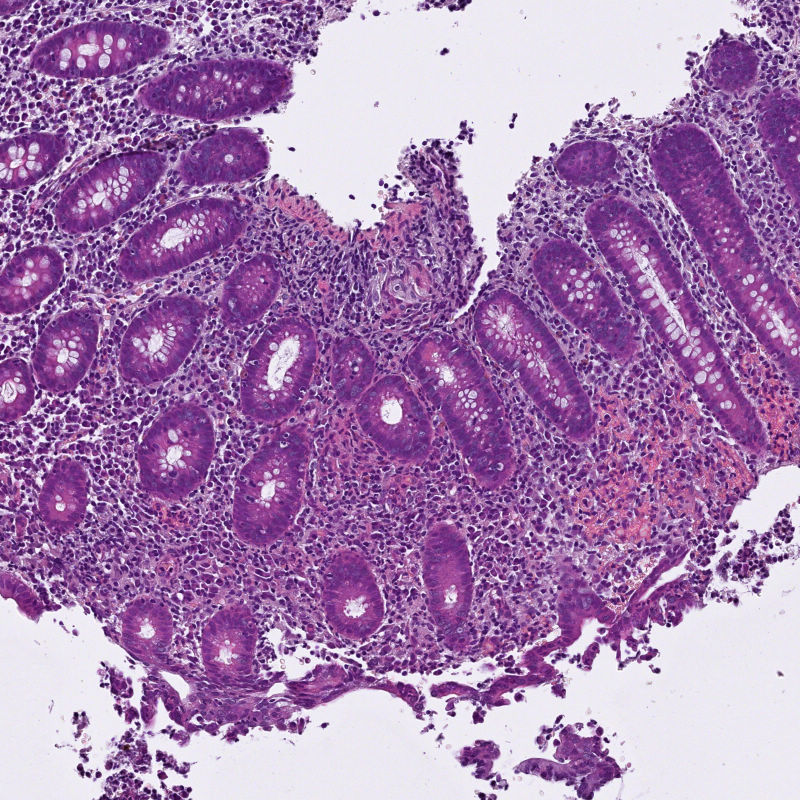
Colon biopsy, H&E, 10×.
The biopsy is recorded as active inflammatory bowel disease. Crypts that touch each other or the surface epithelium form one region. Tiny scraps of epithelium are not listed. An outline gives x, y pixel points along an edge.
Epithelium makes up about 35% of the tissue, in 30 regions, 7 cut by the border.
Epithelium:
32,64 44,74 66,80 107,78 158,56 168,46 169,36 147,24 82,23 43,43
292,79 283,65 262,59 207,60 161,76 141,96 154,111 216,122 279,101
671,128 654,149 656,178 738,314 799,396 799,308 764,259 710,138 691,125
732,41 712,53 708,70 722,89 740,91 754,83 759,62 748,45
778,91 764,100 759,128 777,173 799,209 799,99
55,250 48,246 30,247 5,268 0,276 1,312 12,315 30,310 59,286 64,265
64,137 32,132 6,140 0,145 0,189 17,191 35,185 52,173 66,153
164,158 153,151 136,150 99,162 62,195 56,220 74,234 117,220 155,187 165,171
240,211 225,199 201,197 182,202 156,217 129,241 119,259 119,269 127,278 142,282 186,267 237,239 245,227
267,148 258,136 246,129 219,132 195,145 182,158 178,172 185,182 193,186 245,181 268,167 270,157
274,257 258,254 241,264 229,277 221,300 222,316 229,324 247,324 262,316 270,307 282,281 282,272
546,244 532,268 555,307 614,358 630,358 639,344 636,332 604,275 572,242
556,162 556,169 562,178 580,187 603,183 615,178 618,173 618,152 614,146 604,141 577,143 569,147
597,202 588,212 586,224 611,268 622,276 638,308 708,410 738,444 760,452 768,443 766,431 658,232 641,211 624,200
94,309 76,309 48,327 33,353 32,367 15,358 0,364 2,421 17,420 31,408 36,390 34,374 44,387 54,392 67,391 82,379 97,349 100,326
198,301 182,295 162,298 133,321 120,353 120,370 126,378 147,386 178,370 202,329 205,311
296,317 270,326 249,353 241,373 240,404 251,418 268,423 287,418 306,397 319,346 311,327; excluding 292,339 298,343 298,352 294,361 286,370 280,387 273,389 268,383 270,362 282,343
337,341 332,353 337,398 354,408 364,432 392,457 406,463 425,458 433,431 410,384 397,375 373,383 377,364 368,348 355,337
427,336 411,352 409,366 472,473 484,484 498,486 509,478 514,462 502,402 463,343 443,333
488,295 473,316 481,347 518,379 557,428 577,440 590,436 596,425 590,401 550,330 514,293 500,289
71,460 56,463 38,499 40,516 50,529 59,534 72,530 80,523 88,504 87,476 83,468
193,403 170,410 146,432 137,451 143,487 167,501 186,497 202,482 215,452 214,425
296,427 278,432 236,482 233,524 240,538 252,545 265,546 280,538 301,508 311,450 307,436
0,573 0,595 4,599 13,599 18,609 31,620 39,619 45,608 37,596 25,583 14,575
122,618 122,644 147,670 142,717 148,724 157,712 159,698 169,716 188,733 204,730 213,736 225,724 232,726 229,731 236,736 244,736 256,726 301,735 309,718 290,721 293,712 326,704 357,689 391,693 419,714 424,708 423,697 412,685 382,682 334,663 319,663 303,677 290,679 284,671 269,671 268,679 255,679 252,665 258,630 244,607 221,611 207,624 201,636 203,671 171,657 174,626 168,610 159,602 139,599
341,550 330,562 323,579 322,604 336,630 358,640 373,634 381,625 385,606 366,562 355,553
441,525 426,540 423,579 432,620 451,648 460,651 473,634 470,609 475,582 464,538 451,526
688,548 672,538 664,541 661,547 664,557 635,589 624,612 614,611 588,590 584,581 575,579 566,583 557,609 559,633 553,640 535,647 524,657 524,671 521,674 505,675 495,680 485,691 448,681 434,685 430,689 431,695 438,699 456,696 490,709 505,706 509,703 503,696 505,693 548,682 555,672 548,659 577,641 583,627 592,620 596,620 599,626 597,634 584,650 583,663 588,668 600,652 601,645 609,645 618,658 621,657 622,641 635,650 640,642 634,637 634,631 644,630 648,621 668,628 676,627 683,620 686,610 704,607 708,593 701,583 682,575 657,588 646,600 642,601 641,598 663,573 681,563 689,552
477,740 473,747 463,749 459,759 463,766 475,767 474,776 477,779 490,780 494,777 493,764 499,757 500,752 493,742
519,767 526,775 548,782 564,782 573,787 581,799 593,799 603,786 622,775 617,762 603,749 600,727 593,736 581,737 567,726 554,742 557,750 553,760 532,758